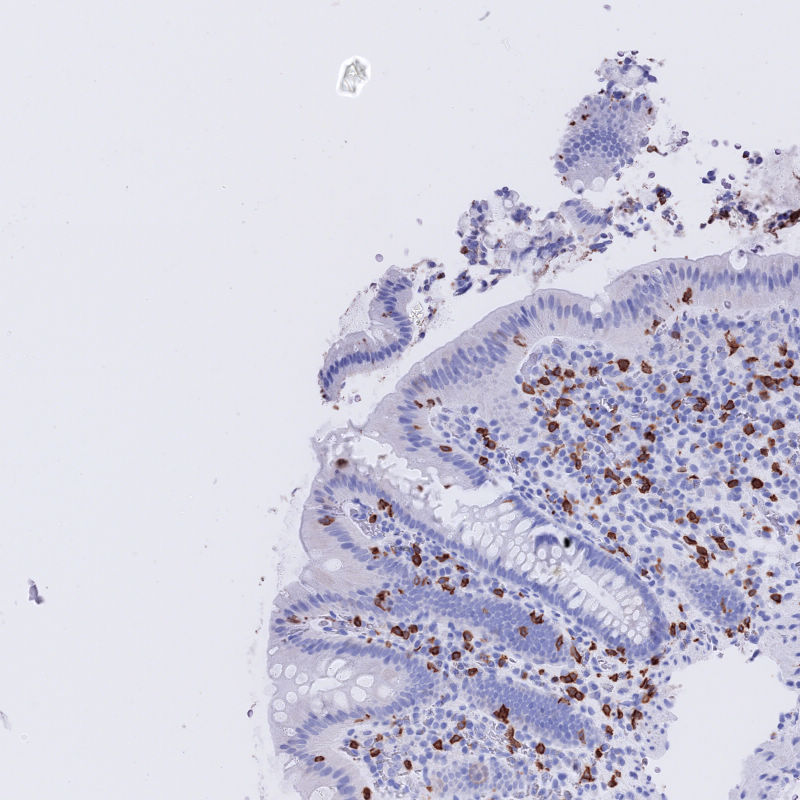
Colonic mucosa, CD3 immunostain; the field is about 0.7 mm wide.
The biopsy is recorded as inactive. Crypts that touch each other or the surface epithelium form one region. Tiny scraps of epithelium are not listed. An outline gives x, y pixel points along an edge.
Epithelium makes up about 45% of the tissue, in 6 regions, 1 cut by the border.
Epithelium:
647,64 639,64 632,55 619,59 604,57 594,70 597,80 606,84 582,99 553,157 553,166 562,184 579,198 562,201 555,211 533,220 530,217 533,207 520,201 517,192 507,186 497,189 494,195 499,200 501,218 510,219 517,227 503,237 487,229 495,221 487,199 474,199 469,204 468,210 459,217 455,233 460,238 459,250 470,266 520,268 528,263 543,264 575,249 586,239 601,238 608,227 616,225 610,209 596,208 583,194 587,189 592,190 597,181 606,183 611,177 616,178 621,168 631,167 649,137 647,132 655,124 658,112 646,85 657,83 658,79
799,254 742,250 738,257 746,263 740,269 733,267 730,251 696,259 664,257 617,276 603,288 607,300 599,293 539,289 495,309 437,348 362,424 349,420 327,437 331,445 316,454 319,468 300,517 298,538 307,562 298,580 273,601 266,673 275,688 267,709 274,753 285,757 283,779 301,799 370,799 358,768 333,749 334,736 429,705 441,691 438,672 414,653 388,643 325,635 312,626 332,611 397,620 433,616 478,630 538,665 575,659 570,640 544,616 510,600 438,587 404,560 370,545 347,517 351,502 364,501 477,569 528,590 624,659 645,661 669,638 669,618 642,578 577,534 533,534 554,522 516,493 505,492 484,506 461,505 455,512 467,517 455,528 444,525 434,513 441,505 431,506 430,495 440,500 440,491 424,489 434,482 429,467 445,490 477,490 489,483 497,488 499,482 435,436 430,408 501,411 519,398 512,372 547,336 601,344 646,336 683,305 740,312 785,303 799,313; excluding 575,573 579,571 582,574 588,576 590,579 595,582 597,582 605,575 609,574 610,577 604,581 602,587 612,595 619,604 619,610 615,614 613,614 606,607 602,606 597,600 593,602 597,605 594,610 591,608 591,606 586,607 585,606 586,602 592,599 592,597 587,591 581,589 573,581; excluding 349,443 361,436 374,439 380,444 388,444 391,446 391,452 398,458 403,458 407,461 406,468 419,470 421,476 426,477 427,479 423,480 418,478 412,480 403,477 402,480 407,482 409,487 406,491 402,490 397,481 400,477 389,471 390,466 383,467 381,465 381,462 385,458 383,455 380,455 376,461 376,465 372,466 366,463 365,458 354,458 352,456 354,450
416,266 388,269 373,289 368,304 369,328 349,334 325,354 316,376 322,403 339,401 348,377 385,370 412,347 416,322 409,315 407,305 418,280
677,569 680,584 692,602 718,624 734,625 747,614 743,594 726,580 692,565
426,786 430,793 441,797 480,796 486,793 508,795 519,788 521,776 498,760 487,763 456,760 434,771
465,683 477,705 500,720 520,724 567,747 585,745 594,738 590,720 565,697 493,675 479,674